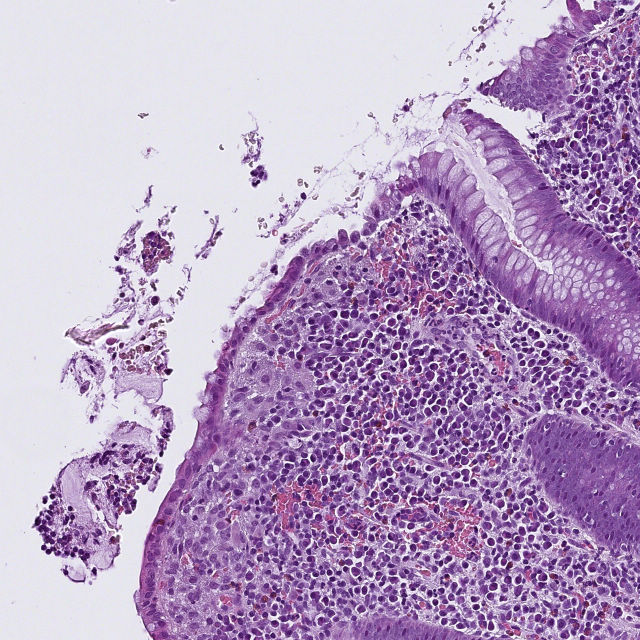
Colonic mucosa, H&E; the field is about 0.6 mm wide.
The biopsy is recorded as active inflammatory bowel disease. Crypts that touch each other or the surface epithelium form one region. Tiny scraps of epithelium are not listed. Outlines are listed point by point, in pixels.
Epithelium makes up about 20% of the tissue, in 4 regions, 4 cut by the border.
Epithelium:
501,124 471,108 453,110 467,138 480,146 487,170 506,191 522,248 511,238 502,217 479,196 476,178 453,156 429,151 398,165 401,174 375,196 360,230 341,230 328,240 304,247 264,295 263,304 250,307 240,318 215,369 205,378 193,444 145,539 135,604 152,639 180,639 165,610 156,560 177,503 191,480 218,450 238,437 238,428 226,417 225,395 247,340 306,268 374,233 408,197 424,197 446,215 483,276 507,299 572,334 615,384 639,394 638,273 602,235 563,209 546,178
611,4 603,0 585,9 577,0 567,0 568,15 548,36 523,48 519,59 483,84 481,92 515,109 540,113 560,109 570,91 569,52 580,37 609,17
545,416 526,443 547,496 597,543 639,558 639,446 574,419
352,628 355,639 513,639 483,639 439,625 385,616 361,620